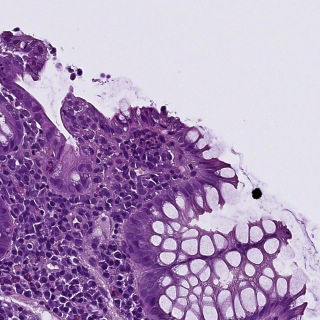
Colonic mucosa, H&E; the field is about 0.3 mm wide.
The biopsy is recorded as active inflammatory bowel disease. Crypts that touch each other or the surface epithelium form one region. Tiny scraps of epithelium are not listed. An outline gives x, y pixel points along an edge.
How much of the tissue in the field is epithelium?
About 45%.
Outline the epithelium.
(0, 94) (0, 154) (6, 154) (22, 141) (24, 125) (17, 111)
(0, 36) (11, 52) (0, 58) (0, 82) (34, 119) (35, 158) (55, 189) (69, 195) (84, 191) (95, 171) (94, 149) (84, 140) (78, 112) (116, 137) (139, 130) (165, 132) (196, 164) (190, 179) (147, 203) (124, 229) (124, 244) (139, 270) (139, 293) (151, 317) (303, 319) (305, 291) (294, 291) (291, 277) (274, 265) (291, 235) (283, 223) (270, 218) (250, 223) (244, 241) (235, 229) (226, 233) (197, 224) (212, 211) (212, 194) (223, 206) (225, 188) (239, 183) (233, 166) (210, 154) (211, 142) (197, 127) (152, 107) (131, 107) (106, 116) (70, 91) (59, 118) (76, 148) (41, 104) (15, 82) (25, 73) (34, 80) (41, 74) (49, 47) (27, 34) (5, 31)
(0, 197) (0, 260) (10, 246) (13, 226) (8, 209)